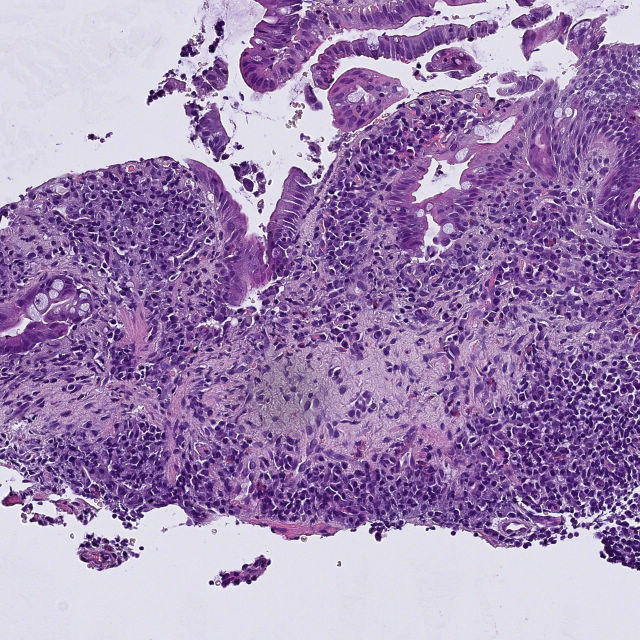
Colon biopsy, H&E, 10×.
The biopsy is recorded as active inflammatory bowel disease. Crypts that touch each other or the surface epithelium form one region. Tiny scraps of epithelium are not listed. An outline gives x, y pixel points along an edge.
Epithelium:
189,101 184,105 186,114 193,116 198,123 196,132 203,144 215,156 220,157 226,150 229,136 218,110 213,108 199,119 197,112 202,108 194,101 192,103
222,61 218,60 213,67 202,75 194,75 192,77 194,94 197,97 206,97 225,87 229,73
240,71 250,88 266,94 292,80 330,36 345,29 395,29 414,17 432,15 436,2 464,6 488,0 385,0 305,13 302,0 254,0 264,14 241,55
498,24 479,21 469,27 451,23 434,26 415,35 385,33 376,42 366,39 341,40 328,47 311,66 313,84 308,84 304,89 305,99 313,109 320,109 322,105 313,88 326,89 335,126 345,132 358,130 404,98 407,91 397,79 364,67 352,68 334,78 341,59 363,56 377,60 382,57 407,64 435,46 447,45 455,40 460,43 472,42 477,38 492,35 497,31
639,44 605,43 598,20 564,14 536,28 552,14 549,7 515,19 513,27 525,31 527,58 556,40 577,58 576,74 563,88 535,75 501,74 498,80 513,86 499,88 503,99 497,102 485,89 449,92 466,103 477,98 478,115 458,134 423,146 390,188 387,206 401,249 431,260 475,224 487,195 531,166 549,178 570,175 592,150 605,150 612,171 597,211 617,228 618,247 639,255; excluding 466,164 457,187 452,187 423,201 417,200 415,193 420,188 421,181 429,170 433,156 452,165; excluding 514,118 511,128 496,142 486,142 476,132 478,125 489,125 494,122 501,122 509,117
426,66 432,73 448,73 457,80 471,76 479,70 472,57 454,47 440,49
299,167 284,182 262,239 248,232 248,218 219,175 201,162 191,163 223,230 223,251 216,266 216,297 221,304 236,306 253,290 291,272 295,244 314,191 308,174
94,297 74,277 45,276 19,299 0,307 0,357 19,355 62,336 71,325 94,314
Epithelium makes up about 20% of the tissue, in 8 regions, 3 cut by the border.